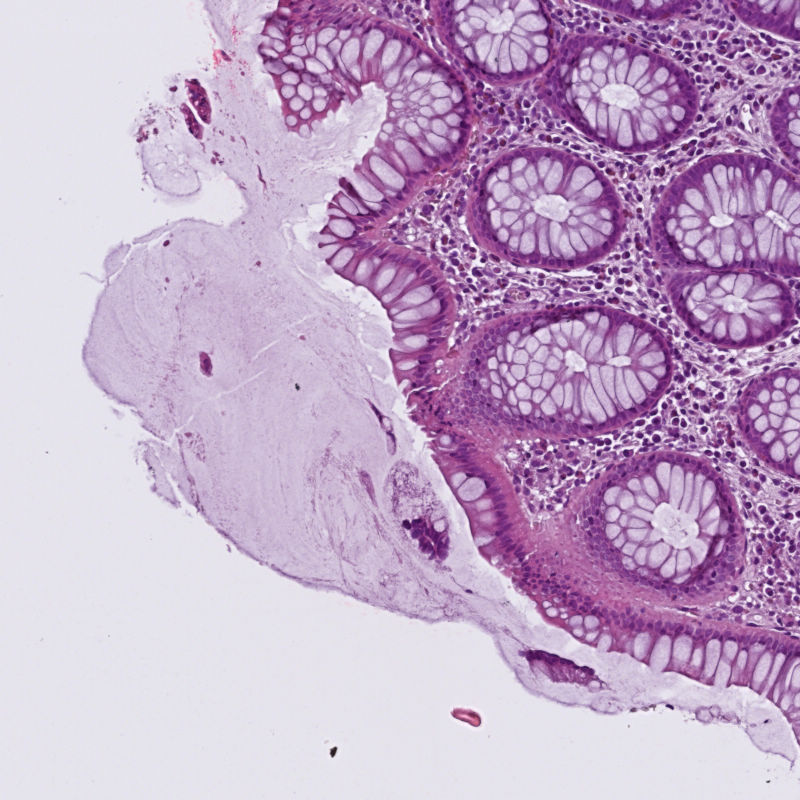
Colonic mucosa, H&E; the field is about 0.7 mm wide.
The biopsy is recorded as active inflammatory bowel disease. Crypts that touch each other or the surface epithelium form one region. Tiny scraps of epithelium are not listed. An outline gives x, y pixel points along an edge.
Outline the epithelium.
(278, 0) (255, 45) (289, 132) (353, 104) (370, 83) (385, 95) (385, 119) (353, 170) (374, 197) (342, 178) (318, 247) (385, 310) (393, 375) (480, 554) (582, 644) (648, 666) (665, 648) (664, 672) (708, 686) (725, 673) (726, 686) (764, 696) (799, 746) (798, 641) (661, 609) (718, 602) (745, 569) (736, 500) (707, 460) (658, 451) (621, 463) (549, 530) (531, 526) (498, 465) (517, 443) (594, 436) (654, 407) (674, 371) (663, 334) (618, 309) (561, 305) (510, 314) (451, 346) (457, 311) (443, 274) (383, 228) (462, 160) (475, 120) (467, 84) (354, 0); excluding (659, 506) (674, 503) (677, 508) (694, 515) (698, 527) (697, 537) (705, 547) (702, 555) (689, 547) (679, 548) (655, 537) (653, 515)
(436, 0) (438, 35) (467, 69) (499, 86) (542, 74) (539, 98) (605, 147) (661, 148) (694, 120) (693, 82) (653, 51) (602, 35) (562, 41) (543, 0); excluding (601, 90) (611, 84) (626, 85) (636, 92) (638, 103) (631, 108) (619, 108) (604, 101)
(581, 0) (622, 16) (648, 22) (660, 22) (690, 13) (700, 0)
(728, 0) (744, 23) (799, 42) (799, 0)
(798, 84) (786, 89) (775, 102) (769, 124) (774, 142) (799, 171)
(484, 171) (466, 222) (485, 248) (514, 264) (580, 268) (608, 254) (625, 229) (610, 181) (574, 153) (520, 147); excluding (535, 202) (542, 197) (561, 197) (567, 203) (566, 207) (568, 214) (562, 220) (558, 218) (559, 212) (557, 210) (551, 211) (549, 216) (543, 215) (535, 210)
(721, 153) (671, 184) (653, 217) (652, 248) (669, 270) (668, 293) (689, 329) (716, 346) (748, 349) (779, 337) (795, 314) (790, 289) (774, 275) (799, 277) (799, 181) (768, 158)
(782, 368) (753, 379) (733, 412) (753, 452) (799, 481) (799, 369)
(403, 522) (403, 526) (421, 553) (432, 560) (444, 559) (447, 556) (452, 542) (452, 522) (445, 508) (438, 512) (432, 508) (427, 508) (419, 515) (411, 516)
(525, 653) (532, 675) (543, 676) (557, 684) (582, 686) (591, 692) (600, 692) (603, 689) (603, 680) (586, 665) (544, 650) (529, 650)
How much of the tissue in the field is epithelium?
About 45%.